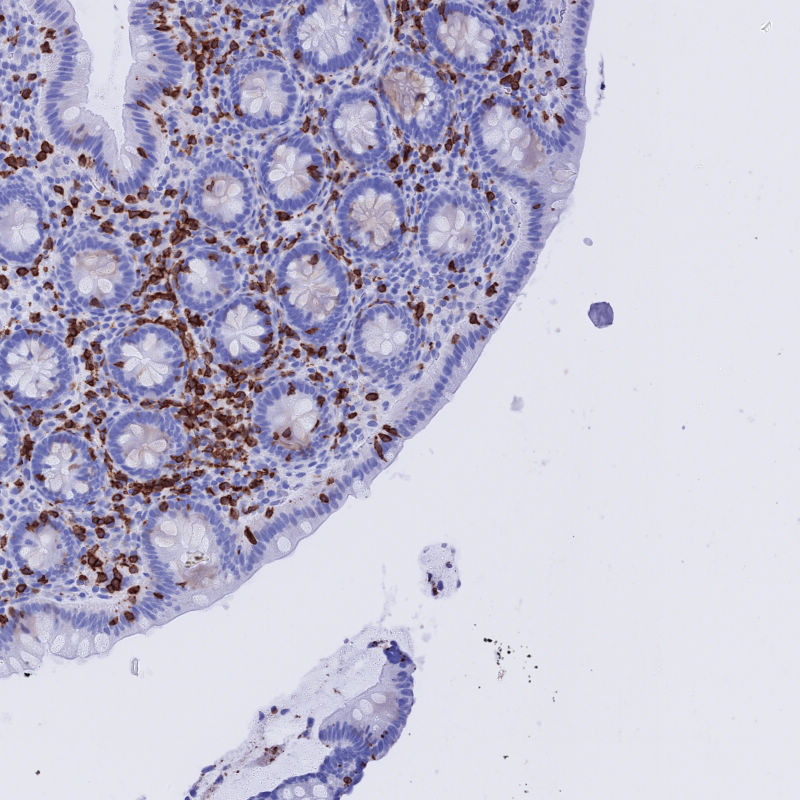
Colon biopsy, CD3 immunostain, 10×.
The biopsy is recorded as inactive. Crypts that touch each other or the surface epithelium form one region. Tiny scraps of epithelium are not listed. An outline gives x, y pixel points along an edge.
Epithelium makes up about 55% of the tissue, in 25 regions, 8 cut by the border.
Epithelium:
595,0 567,0 559,35 559,101 550,118 537,116 503,95 486,98 472,113 469,130 483,168 520,204 520,237 487,300 463,322 440,361 398,403 360,457 336,471 323,486 242,529 234,519 190,497 159,503 141,528 147,574 143,588 112,605 38,600 11,607 0,616 0,678 19,671 32,673 48,654 67,661 88,659 97,654 100,639 111,650 124,638 146,635 186,613 212,607 266,564 291,556 350,496 368,492 397,459 399,448 451,401 522,295 547,240 569,208 591,119 585,50
25,0 39,29 46,70 40,116 50,141 72,154 118,198 141,200 152,189 162,161 162,111 179,95 186,76 185,49 170,23 177,0 129,0 128,42 134,64 124,85 120,145 104,117 86,107 91,50 79,31 70,0
255,58 244,63 231,78 233,110 237,118 251,128 273,127 288,121 295,111 297,88 284,66
285,41 304,68 336,74 365,56 380,39 385,23 375,0 311,0 289,19
348,91 339,95 327,112 327,132 345,159 375,164 389,148 382,107 365,90
398,51 388,57 378,78 381,99 406,134 425,144 438,141 454,107 450,87 419,55
424,16 428,38 456,68 466,72 481,71 493,65 501,55 504,42 500,30 475,8 463,3 443,3
480,0 489,8 520,24 534,23 547,10 547,0
12,183 0,191 0,255 14,263 26,263 47,245 47,210 32,187
85,236 62,251 57,273 75,303 100,313 126,299 134,283 134,269 118,244
186,257 174,267 173,283 183,303 190,309 216,309 209,334 212,349 224,361 241,369 257,365 269,352 274,340 274,326 268,307 253,297 240,297 220,307 219,304 236,287 236,264 217,250 203,249
215,158 204,165 191,182 192,208 211,227 236,229 252,214 253,189 237,165 226,159
293,133 275,140 259,164 259,178 268,198 284,212 310,208 324,178 320,150 308,138
308,243 281,261 275,283 291,323 308,341 326,345 344,320 350,286 335,256 327,248
366,179 347,192 337,211 337,223 346,244 356,254 388,260 407,237 407,205 393,183
442,192 425,204 420,245 426,260 437,271 462,270 478,263 487,252 490,226 482,207 469,195
24,329 0,350 1,390 30,409 46,409 72,390 73,358 53,335
131,329 107,348 111,374 140,395 167,392 182,377 186,365 183,344 173,332 154,324
302,380 274,386 258,400 253,430 262,448 287,462 313,458 327,445 334,428 327,400
387,303 359,314 353,324 352,348 370,372 395,382 414,369 421,333 407,308
0,405 0,478 14,464 19,445 19,433 16,422 6,409
52,435 36,448 33,479 50,501 85,507 103,487 100,461 92,447 78,436
107,437 111,458 139,478 152,478 173,468 189,454 179,421 171,413 127,413
24,517 9,540 12,556 21,572 43,582 71,575 78,563 72,532 45,513
395,641 383,643 376,682 319,723 316,738 331,749 319,767 247,799 341,799 350,795 368,764 385,757 407,725 416,702 413,674 417,665